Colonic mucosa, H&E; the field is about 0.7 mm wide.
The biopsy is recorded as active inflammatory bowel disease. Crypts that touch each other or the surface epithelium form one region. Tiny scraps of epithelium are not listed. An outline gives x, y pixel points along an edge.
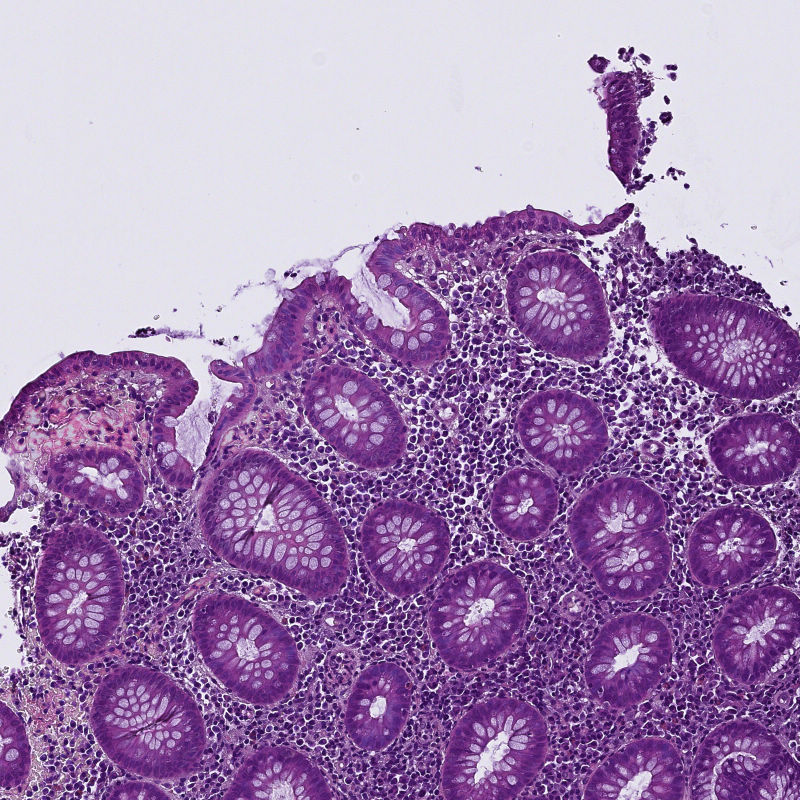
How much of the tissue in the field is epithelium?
About 45%.
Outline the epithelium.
614,72 604,80 602,106 609,134 609,166 619,181 625,183 635,163 641,125 631,76 625,72
632,207 630,204 626,204 599,222 591,218 585,224 579,224 552,211 528,208 489,218 483,223 477,222 472,226 465,225 456,229 429,223 404,226 396,231 394,237 384,239 368,261 369,269 375,277 379,289 394,298 407,311 407,317 400,326 386,324 367,302 361,300 354,293 352,283 335,271 322,271 306,277 298,286 282,297 282,301 263,336 262,344 256,351 231,363 216,360 211,365 211,370 219,379 232,385 232,392 225,400 212,427 205,452 206,458 199,468 179,449 178,426 181,417 194,401 199,384 188,367 179,359 141,350 125,350 111,354 80,351 61,360 21,390 0,422 0,447 6,443 9,434 22,422 28,409 37,403 39,396 48,389 63,386 80,376 105,373 145,375 156,379 161,390 152,432 152,450 156,465 162,477 169,484 184,489 190,488 206,471 222,439 250,412 258,392 258,382 294,366 302,349 307,316 320,302 336,304 348,319 385,353 410,364 426,365 441,359 446,353 451,336 450,324 440,303 402,271 401,265 411,253 421,248 442,249 451,253 477,252 497,240 505,240 514,235 539,232 546,235 575,233 586,237 599,236 615,230 630,216
523,260 509,276 506,290 510,316 518,328 559,357 581,361 599,354 608,344 611,322 597,276 579,259 560,251 545,251
318,372 304,392 305,413 313,427 362,467 382,469 396,462 406,446 406,426 388,395 370,378 343,365
655,305 650,317 655,339 678,370 698,384 742,400 770,399 799,386 799,339 772,312 713,295 681,294
51,455 45,479 53,490 112,516 126,515 141,504 144,479 139,467 122,451 81,446
217,469 199,501 207,544 233,565 311,596 335,592 346,578 348,548 319,494 265,451 241,451
391,500 376,507 366,519 361,549 385,588 407,596 422,590 438,574 448,554 450,534 444,521 431,511 407,501
518,469 498,483 492,496 492,516 504,533 527,541 547,530 559,499 555,485 546,474 535,469
537,394 518,418 518,434 525,448 560,472 577,472 592,464 605,450 609,438 597,407 567,390
616,477 579,501 569,531 576,553 602,589 615,598 636,600 650,595 668,575 672,553 665,534 666,511 648,486
762,516 748,508 726,506 696,526 688,558 701,582 732,586 750,579 774,559 777,542
774,413 732,420 715,433 710,455 722,473 748,486 771,484 791,476 799,465 799,432 788,420
64,526 54,533 41,562 35,588 36,616 52,656 65,664 83,664 96,657 111,638 121,617 125,584 120,558 102,535 82,526
206,598 196,607 193,634 211,672 244,700 268,706 282,699 299,668 299,654 288,632 243,598 223,594
491,561 476,562 451,577 430,611 431,635 439,653 460,670 479,667 503,653 526,617 528,602 521,583 508,569
646,615 620,617 595,640 585,679 601,702 619,708 636,705 659,682 672,655 672,640 663,623
782,587 763,586 745,593 728,607 715,630 716,658 740,682 762,681 799,639 799,599
0,702 0,786 10,788 28,776 32,757 22,720
111,674 97,693 90,716 106,754 120,766 150,778 167,780 193,773 207,737 191,695 167,676 139,666
316,766 301,753 279,747 253,754 223,799 332,799
391,663 366,670 346,702 346,729 352,740 367,750 389,745 410,712 413,691 409,678
540,714 508,697 477,705 448,747 442,778 446,799 511,799 530,784 548,748; excluding 504,733 507,736 507,741 502,742 493,748 493,754 491,757 492,769 486,770 484,775 477,781 475,779 475,775 478,771 478,763 482,754 488,751 488,744 491,741 496,740 500,733
679,753 661,739 633,742 613,754 593,775 585,799 684,799 686,784
703,742 691,774 690,799 799,799 799,764 760,724 726,723
107,799 173,799 158,787 143,782 117,784